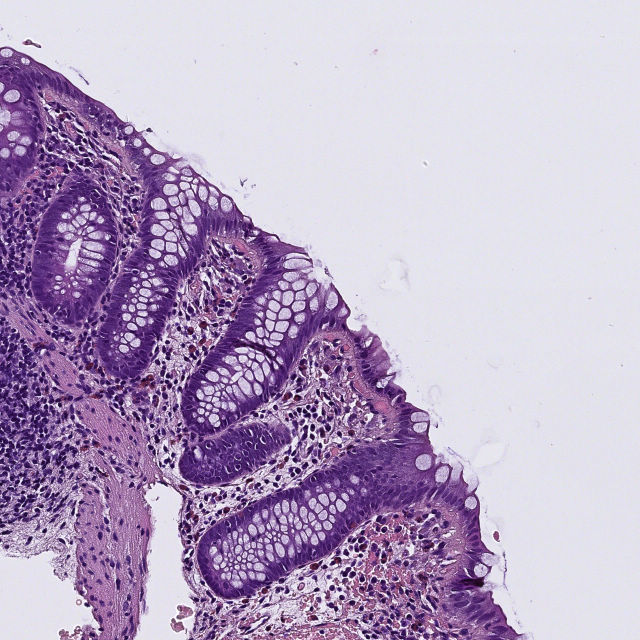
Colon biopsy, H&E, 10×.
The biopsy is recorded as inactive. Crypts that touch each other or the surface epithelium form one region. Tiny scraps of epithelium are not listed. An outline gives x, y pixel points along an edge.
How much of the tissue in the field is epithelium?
About 45%.
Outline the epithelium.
0,48 0,198 13,195 34,170 45,129 41,96 61,99 116,143 145,189 139,244 113,289 96,341 110,375 129,380 149,367 180,287 204,256 208,240 219,239 253,255 257,278 225,335 184,389 181,412 187,426 210,436 268,403 314,337 339,338 347,344 360,382 385,415 382,440 354,447 333,465 254,502 203,536 196,558 212,591 227,600 250,597 330,554 377,514 411,506 438,508 450,518 456,537 456,555 442,593 444,611 467,626 474,639 522,639 486,589 492,554 482,539 476,492 435,452 427,415 395,382 394,367 379,338 365,326 358,330 348,326 351,310 338,290 312,276 313,264 301,249 257,226 230,196 193,167 158,150 133,124 61,73 9,46
82,170 71,177 44,217 32,262 36,299 67,326 82,321 97,304 118,253 112,209
293,433 278,421 242,426 188,449 179,461 179,469 191,483 224,486 264,465 290,444